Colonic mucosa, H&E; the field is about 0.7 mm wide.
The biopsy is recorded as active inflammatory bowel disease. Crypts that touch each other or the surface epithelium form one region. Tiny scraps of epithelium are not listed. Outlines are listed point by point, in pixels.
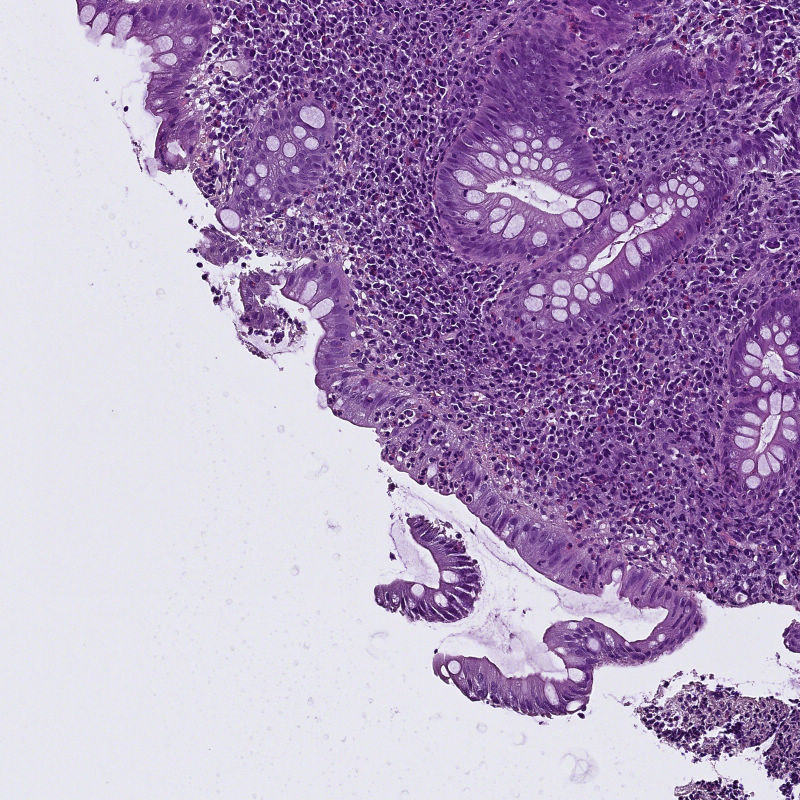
Epithelium makes up about 35% of the tissue, in 9 regions, 5 cut by the border.
Epithelium:
75,0 80,15 92,11 88,25 105,16 102,32 113,36 127,21 123,37 150,50 145,106 159,120 154,156 167,172 183,169 194,157 202,126 189,109 186,88 209,44 208,13 194,0
319,104 283,105 261,119 233,192 216,211 221,228 211,225 201,231 209,240 199,247 205,260 216,266 237,263 249,254 236,239 247,222 317,184 333,133 332,121
799,93 771,128 722,150 715,164 668,167 613,198 567,102 566,59 544,31 520,29 438,171 438,214 453,246 483,262 541,258 572,239 534,267 503,315 526,339 573,339 705,233 744,174 799,168; excluding 487,189 489,185 499,181 538,181 554,189 561,195 574,200 575,203 572,207 561,213 550,213 509,193 490,192
575,4 599,38 619,43 628,34 631,15 653,0 575,0
738,59 726,49 710,53 700,61 693,61 674,52 657,54 648,58 633,73 628,88 637,93 659,97 702,91 729,78
240,280 243,317 252,327 266,329 273,324 274,312 265,299 271,294 271,286 279,285 281,280 285,281 281,294 307,307 323,330 314,358 315,382 326,394 326,404 336,417 375,430 384,462 419,485 443,496 454,495 509,548 551,581 592,596 601,595 611,585 621,599 640,610 666,612 647,637 628,640 591,618 555,623 543,641 563,663 566,676 561,679 541,673 507,676 485,658 438,653 432,669 443,682 453,684 465,695 518,713 564,715 586,708 598,666 633,667 654,660 687,641 700,628 703,616 694,599 649,572 613,557 589,558 565,533 513,511 498,497 487,472 444,417 422,407 413,392 390,389 353,370 350,288 341,269 316,262 293,270 259,270
793,296 779,296 762,309 730,355 731,404 720,463 725,487 747,501 779,490 799,456 799,302
407,520 410,533 432,556 438,569 438,584 432,587 423,582 397,580 384,585 384,608 431,623 457,621 474,607 481,591 482,581 476,564 465,546 422,515
793,620 783,631 783,642 789,651 799,653 799,622